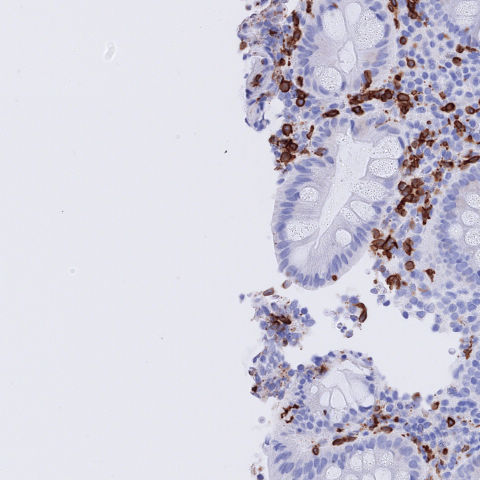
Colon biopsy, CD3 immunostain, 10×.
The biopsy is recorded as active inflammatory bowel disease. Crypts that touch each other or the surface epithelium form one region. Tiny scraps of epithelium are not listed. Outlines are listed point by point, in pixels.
Epithelium:
384,114 326,116 277,193 272,240 278,270 301,288 316,290 338,281 378,240 385,216 393,212 410,147 402,129; excluding 380,145 382,150 380,153 388,153 389,155 369,157 364,175 353,186 355,189 351,191 345,209 339,212 330,225 320,233 320,228 314,223 320,220 337,172 337,156 341,146 337,137 340,134 346,136 349,133 354,143 370,144 372,148
320,0 295,48 298,82 325,99 370,90 393,67 394,24 382,0
425,0 429,14 444,32 465,48 479,52 479,0
479,163 463,171 445,191 431,229 436,264 474,289 479,289
298,367 279,422 262,444 269,479 376,479 379,469 389,479 423,479 421,457 400,436 378,434 324,450 310,446 379,406 382,375 370,357 331,350; excluding 322,381 335,367 344,375 349,385 350,392 352,392 354,384 359,384 362,387 365,395 362,398 357,398 353,394 352,396 354,401 352,403 349,403 342,390 338,386 327,388 322,383
479,348 466,363 465,372 461,381 463,386 470,393 472,393 478,398 479,398
479,453 469,459 454,474 454,479 479,479
Epithelium makes up about 45% of the tissue, in 7 regions, 6 cut by the border.